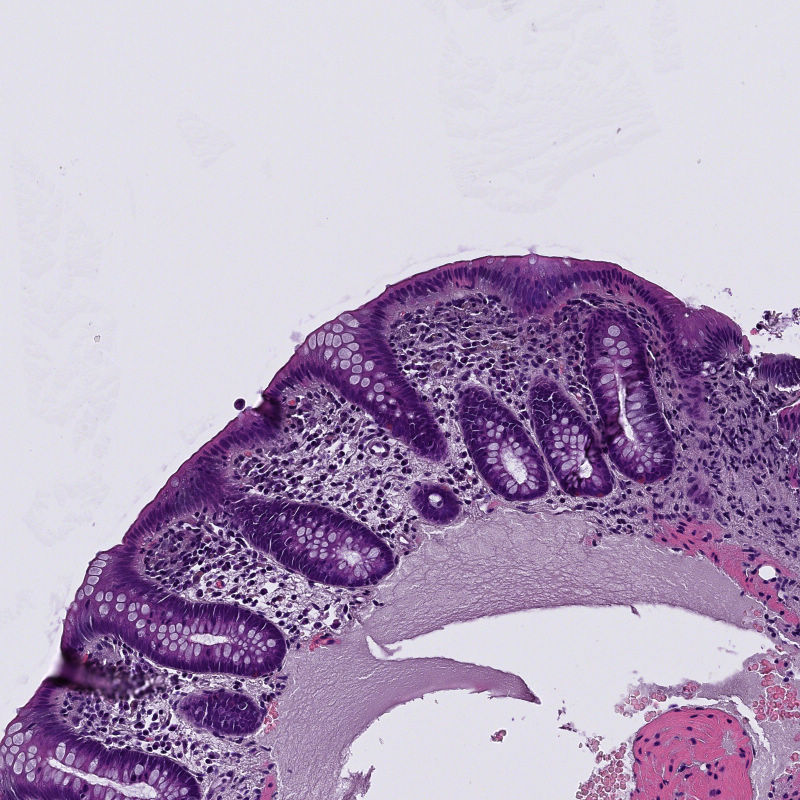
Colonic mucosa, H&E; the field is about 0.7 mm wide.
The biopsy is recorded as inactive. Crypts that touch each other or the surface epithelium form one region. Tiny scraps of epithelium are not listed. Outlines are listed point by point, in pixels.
Epithelium:
(799, 357) (764, 353) (753, 358) (746, 336) (731, 319) (689, 307) (657, 284) (609, 262) (535, 253) (458, 260) (393, 284) (312, 332) (275, 375) (260, 404) (188, 459) (120, 543) (90, 563) (62, 623) (56, 670) (17, 713) (0, 743) (0, 799) (202, 799) (200, 786) (180, 763) (105, 747) (71, 729) (61, 710) (82, 656) (103, 636) (120, 638) (161, 666) (195, 674) (253, 679) (282, 665) (284, 634) (260, 614) (233, 603) (189, 601) (142, 575) (144, 548) (177, 520) (195, 513) (221, 516) (284, 568) (326, 586) (373, 587) (392, 572) (392, 550) (366, 526) (317, 504) (249, 495) (233, 484) (230, 470) (238, 454) (281, 434) (286, 412) (282, 398) (316, 384) (359, 406) (417, 456) (434, 463) (446, 459) (450, 449) (388, 345) (390, 326) (404, 312) (466, 291) (494, 295) (526, 317) (544, 315) (584, 293) (633, 301) (658, 320) (686, 395) (683, 408) (695, 419) (702, 417) (704, 394) (735, 354) (743, 356) (732, 368) (746, 386) (763, 382) (784, 389) (799, 384)
(459, 393) (464, 442) (483, 479) (498, 495) (514, 503) (542, 498) (553, 482) (577, 498) (599, 499) (612, 491) (591, 426) (554, 381) (536, 380) (528, 395) (545, 459) (512, 411) (474, 385)
(602, 308) (587, 323) (588, 383) (610, 459) (626, 477) (650, 485) (672, 474) (677, 447) (654, 388) (639, 328) (624, 312)
(413, 489) (410, 502) (421, 517) (437, 526) (446, 526) (456, 520) (461, 505) (452, 491) (432, 482) (419, 483)
(799, 403) (782, 410) (769, 422) (771, 429) (779, 439) (788, 440) (799, 437)
(179, 707) (179, 712) (190, 724) (221, 736) (253, 733) (261, 719) (260, 711) (250, 697) (225, 690) (193, 694)
Epithelium makes up about 35% of the tissue, in 6 regions, 2 cut by the border.